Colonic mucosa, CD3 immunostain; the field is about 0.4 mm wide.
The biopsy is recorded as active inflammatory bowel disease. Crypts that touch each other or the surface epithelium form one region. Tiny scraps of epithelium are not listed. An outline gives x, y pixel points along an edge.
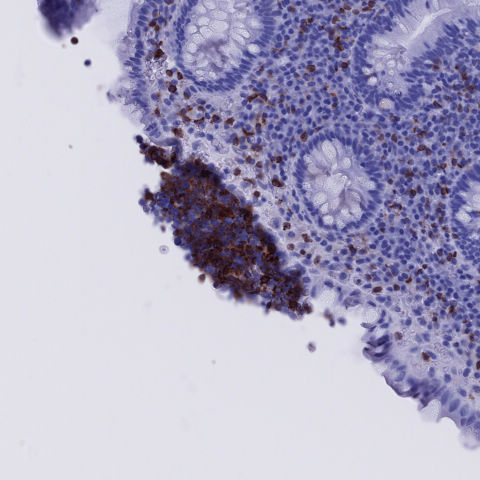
Epithelium:
37,11 50,31 74,33 102,7 103,0 39,0
129,0 124,28 114,41 120,63 114,98 122,106 124,116 139,127 152,143 172,147 174,142 151,108 145,45 150,27 165,0
184,0 168,39 174,62 199,89 231,92 275,41 277,1
479,0 391,0 355,46 357,92 387,115 413,110 448,58 466,41 479,39
327,130 300,149 294,185 318,226 348,234 366,224 381,206 383,161 367,143 339,130
460,177 453,188 450,219 452,236 463,257 479,272 479,162
311,276 308,290 311,297 325,299 328,308 344,315 352,313 361,317 359,326 362,331 356,336 361,352 385,384 398,397 411,399 421,417 433,416 438,422 447,419 464,437 472,439 479,446 479,407 400,353 391,319 380,304 357,290 334,283 323,276
Epithelium makes up about 35% of the tissue, in 7 regions, 6 cut by the border.